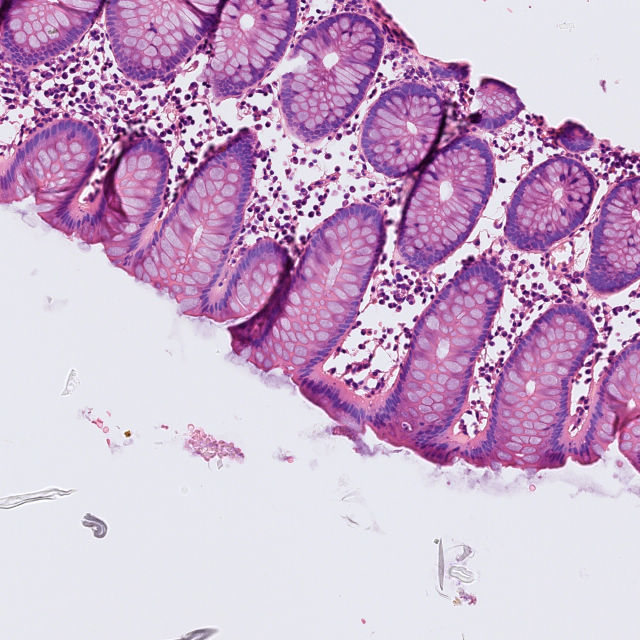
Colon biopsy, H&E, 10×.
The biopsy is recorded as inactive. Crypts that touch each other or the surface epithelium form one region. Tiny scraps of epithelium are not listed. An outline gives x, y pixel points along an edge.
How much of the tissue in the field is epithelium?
About 65%.
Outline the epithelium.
0,160 0,204 32,196 49,226 101,244 114,266 166,291 184,313 220,323 239,320 230,329 234,353 263,371 281,369 352,440 369,427 441,467 460,462 527,471 557,469 568,459 589,465 616,440 639,473 639,338 605,368 589,415 573,434 573,382 598,338 588,314 573,304 552,306 517,339 494,386 485,428 467,440 456,436 503,303 505,281 491,258 466,264 417,319 385,394 363,398 324,370 360,313 388,223 378,208 355,202 310,234 297,261 280,243 263,239 228,270 254,189 258,140 247,128 206,154 152,232 172,164 155,140 125,141 100,199 88,207 79,197 103,146 87,122 60,120
0,43 8,61 27,70 66,53 104,15 110,49 125,76 139,83 164,80 200,48 208,56 205,71 214,94 228,99 282,60 299,3 0,0
364,15 344,12 328,17 295,45 293,54 306,58 306,68 284,76 279,100 287,127 305,143 337,132 366,97 385,40 379,27
404,82 369,109 360,145 374,170 408,182 396,248 407,266 424,272 466,242 497,174 492,151 463,132 443,145 448,113 441,97 423,83
438,71 440,78 451,83 465,80 470,75 471,71 466,64 459,62 448,63
485,77 475,91 480,107 468,119 471,125 494,132 511,124 525,105 515,88 497,78
568,122 557,134 559,142 566,149 576,153 587,151 594,143 593,136 582,125
582,162 553,156 521,181 505,214 504,233 511,246 527,253 544,252 585,221 598,185
639,176 613,186 602,200 593,229 585,279 594,292 603,296 622,291 639,280